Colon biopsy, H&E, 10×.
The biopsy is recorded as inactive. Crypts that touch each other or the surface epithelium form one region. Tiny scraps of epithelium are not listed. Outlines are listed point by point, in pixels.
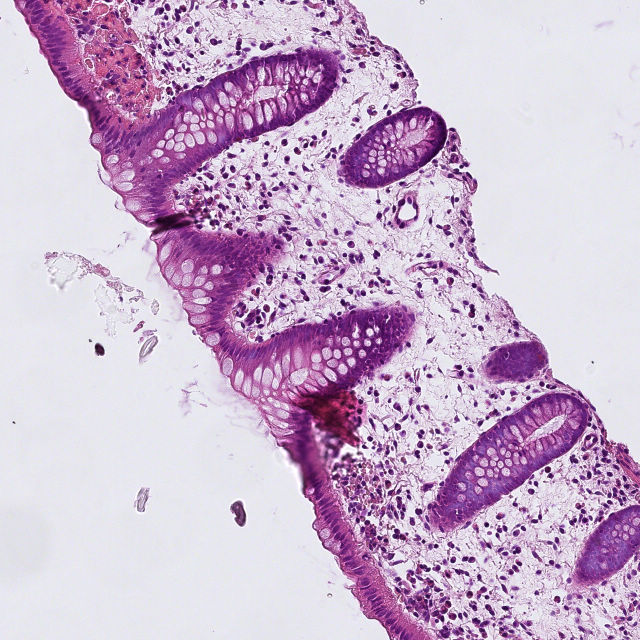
Epithelium:
13,0 58,83 86,111 90,142 126,210 151,229 155,259 167,283 179,292 188,321 233,388 257,407 297,466 302,493 313,506 317,536 352,582 360,608 390,639 434,639 402,610 356,539 313,428 319,408 403,348 416,315 405,305 357,310 252,343 233,328 232,307 286,255 285,241 263,231 230,235 196,230 173,198 174,187 236,143 292,127 323,106 339,84 337,61 315,48 256,57 184,92 144,120 129,120 83,64 73,30 51,0
445,121 425,107 406,108 384,118 348,150 342,161 346,181 375,189 415,173 443,148 448,135
544,348 535,341 501,347 488,360 485,372 493,380 516,383 530,379 546,362
586,404 571,393 547,393 483,433 457,460 430,506 434,527 455,529 568,453 588,426
639,505 613,513 590,536 576,563 575,578 580,584 608,579 639,550
Epithelium makes up about 35% of the tissue, in 5 regions, 2 cut by the border.